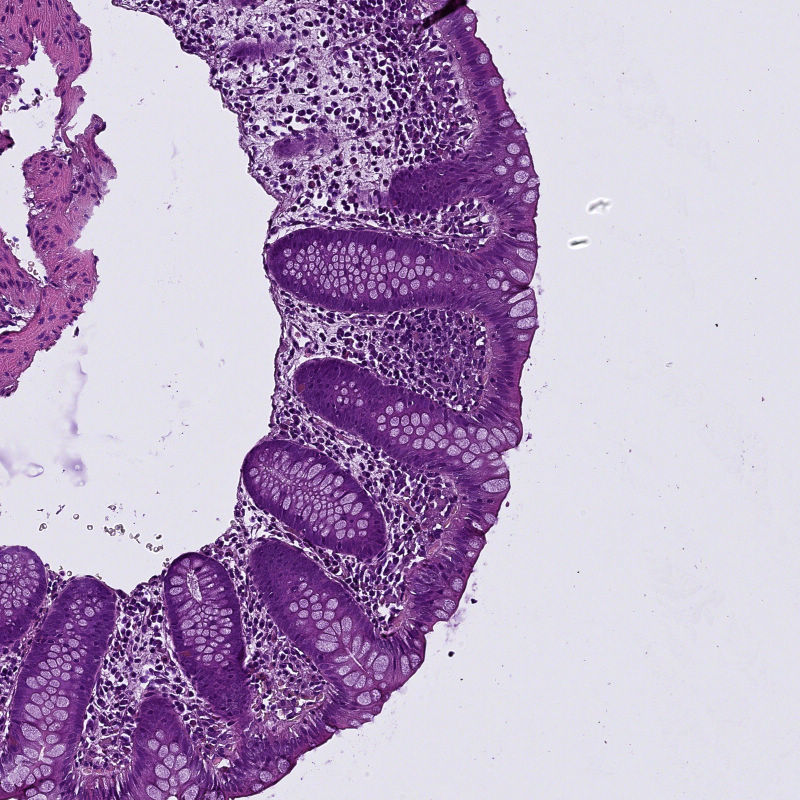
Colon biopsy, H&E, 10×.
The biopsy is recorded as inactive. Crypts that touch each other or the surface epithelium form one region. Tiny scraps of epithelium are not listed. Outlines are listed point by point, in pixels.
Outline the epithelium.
470,0 423,0 430,7 431,23 454,50 478,127 461,158 400,171 392,178 386,202 406,213 425,213 473,197 496,216 494,236 481,249 461,253 366,229 313,227 279,239 268,253 268,267 278,284 319,307 381,315 451,308 485,325 491,349 486,393 468,413 384,384 340,359 308,361 294,375 299,396 319,416 406,465 448,476 458,489 459,508 441,547 406,577 401,625 391,633 378,632 350,594 303,553 275,539 264,541 250,555 261,598 329,686 325,698 280,729 263,727 252,714 241,606 232,581 206,553 185,553 163,578 170,634 186,675 231,727 236,747 224,766 206,765 171,703 154,696 139,708 128,764 108,775 84,776 75,769 77,745 116,625 117,600 94,577 73,580 37,633 18,677 9,733 0,746 0,799 239,799 260,794 287,776 307,752 378,715 422,666 434,626 457,611 511,487 505,456 524,434 521,378 539,326 531,283 539,258 540,181 503,78 477,35
235,51 240,60 251,63 282,54 285,45 280,41 245,42
249,452 241,477 260,509 307,542 365,560 384,548 387,528 380,511 327,455 279,438 263,440
26,546 0,551 0,654 27,632 47,592 44,565
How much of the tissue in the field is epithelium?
About 45%.